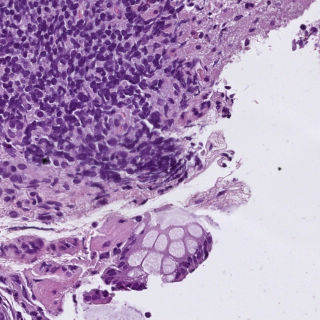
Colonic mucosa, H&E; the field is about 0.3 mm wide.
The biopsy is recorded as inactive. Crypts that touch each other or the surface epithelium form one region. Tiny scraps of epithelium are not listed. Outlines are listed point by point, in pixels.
Epithelium:
(212, 235) (196, 221) (163, 226) (146, 218) (141, 225) (133, 224) (127, 231) (125, 245) (101, 277) (111, 289) (93, 289) (83, 299) (93, 306) (109, 304) (117, 291) (146, 289) (150, 275) (159, 276) (168, 284) (177, 283) (209, 256)
Epithelium makes up about 10% of the tissue, in 1 region.